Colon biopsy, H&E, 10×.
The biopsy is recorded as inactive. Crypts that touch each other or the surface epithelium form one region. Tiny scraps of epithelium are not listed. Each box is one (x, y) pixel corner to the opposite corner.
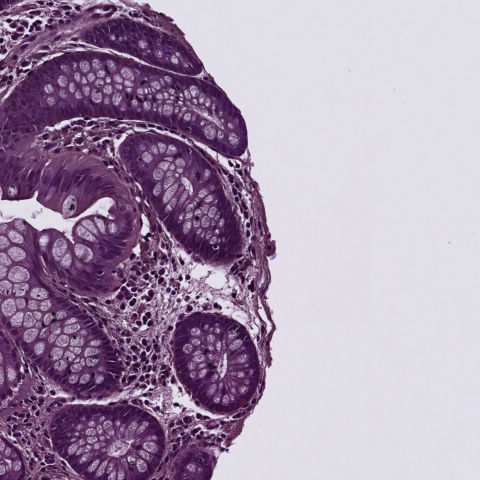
Epithelium:
(0, 17) to (249, 405)
(120, 133) to (245, 267)
(172, 313) to (263, 415)
(0, 434) to (29, 479)
(49, 405) to (167, 479)
(172, 446) to (216, 479)
Epithelium makes up about 60% of the tissue, in 6 regions, 4 cut by the border.